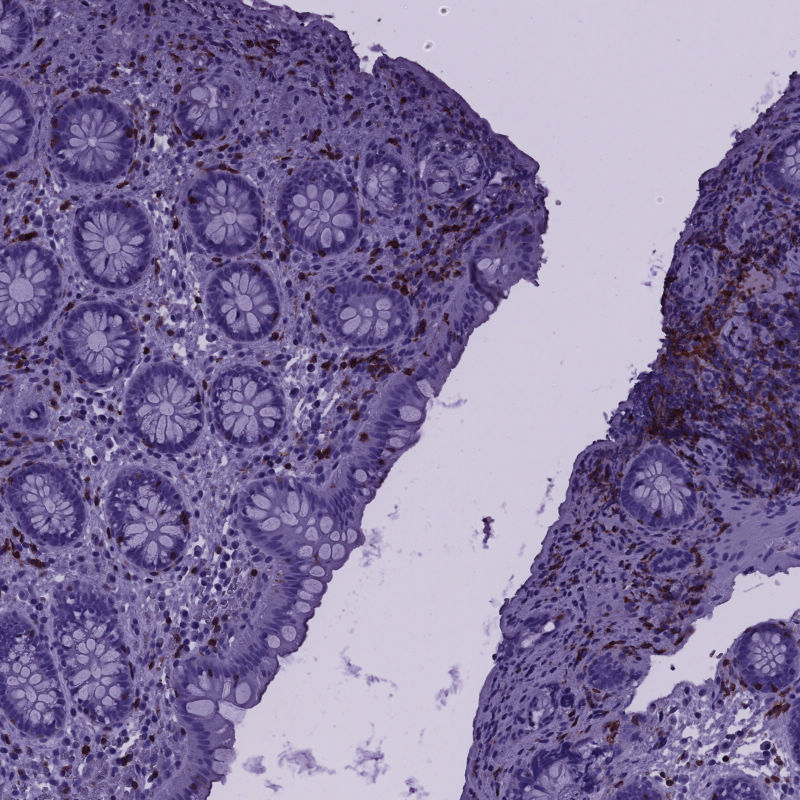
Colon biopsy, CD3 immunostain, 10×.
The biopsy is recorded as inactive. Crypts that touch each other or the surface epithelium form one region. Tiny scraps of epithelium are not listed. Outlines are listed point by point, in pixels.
Epithelium makes up about 35% of the tissue, in 29 regions, 11 cut by the border.
Epithelium:
0,78 0,169 24,155 34,128 29,98 20,86
16,0 0,0 0,65 18,58 32,40 31,20
85,95 67,103 53,118 49,147 57,171 73,182 99,185 118,178 126,169 135,131 118,105
233,77 211,74 183,87 178,99 177,119 189,137 213,141 231,128 244,98 241,85
40,245 16,244 0,254 0,348 14,347 41,328 61,297 59,267
94,203 82,211 72,229 73,254 86,277 96,284 128,289 143,278 155,251 151,222 130,201
532,222 511,220 475,247 467,260 468,277 420,358 382,391 352,453 325,487 277,476 253,482 240,493 236,517 244,533 272,557 273,579 257,616 223,657 193,655 175,671 171,684 186,732 185,759 151,799 209,799 214,785 225,781 237,756 231,713 255,706 281,662 306,639 333,573 364,542 367,506 396,462 417,442 429,404 458,365 473,332 514,285 536,277 542,246
207,172 187,192 188,223 199,242 209,250 225,256 243,253 254,246 263,228 264,211 254,187 240,176
300,168 279,190 277,215 290,241 310,253 342,253 359,232 354,192 325,166
372,153 361,168 361,189 376,216 389,221 400,213 406,201 410,177 406,165 390,153
475,143 450,137 434,145 424,170 425,186 430,196 455,201 470,194 479,184 487,164
799,132 780,141 769,152 764,164 764,175 770,185 794,198 799,198
98,301 83,304 69,315 61,328 59,341 64,357 75,372 87,382 103,387 118,383 136,358 139,337 134,322 114,303
154,363 128,386 123,404 126,424 147,447 180,453 195,444 203,429 201,390 181,365
236,262 217,271 204,285 211,319 227,337 253,342 275,328 281,302 265,269 251,262
228,367 217,374 210,389 215,427 230,443 260,447 280,432 287,417 285,399 261,369
319,295 317,311 325,326 339,339 357,347 387,344 397,339 411,321 405,298 377,282 341,282
13,474 4,497 27,536 53,548 67,547 81,537 87,511 63,469 37,463
127,466 107,486 108,523 131,564 145,572 164,571 185,551 190,513 169,481 150,469
649,448 631,464 624,478 622,503 648,527 678,527 696,513 697,486 676,457 660,447
85,580 65,582 52,597 51,627 61,674 31,619 14,608 0,613 0,708 18,730 35,739 53,737 64,728 65,688 100,726 122,723 132,709 132,663 119,612 106,594
565,613 534,613 521,619 505,634 504,641 514,653 524,654 538,649 554,638 567,624
692,556 685,550 670,548 654,557 650,562 650,568 657,575 680,572 692,565
773,621 748,628 733,647 733,662 740,675 761,692 784,687 798,669 798,641 790,629
624,747 580,737 545,749 513,774 504,799 600,799 607,771
586,669 589,683 600,690 611,690 638,678 640,670 610,652 598,655
799,698 793,703 783,728 785,750 799,769
608,799 665,799 657,788 638,782 628,784
767,799 760,783 755,778 745,773 738,773 720,778 716,782 708,798